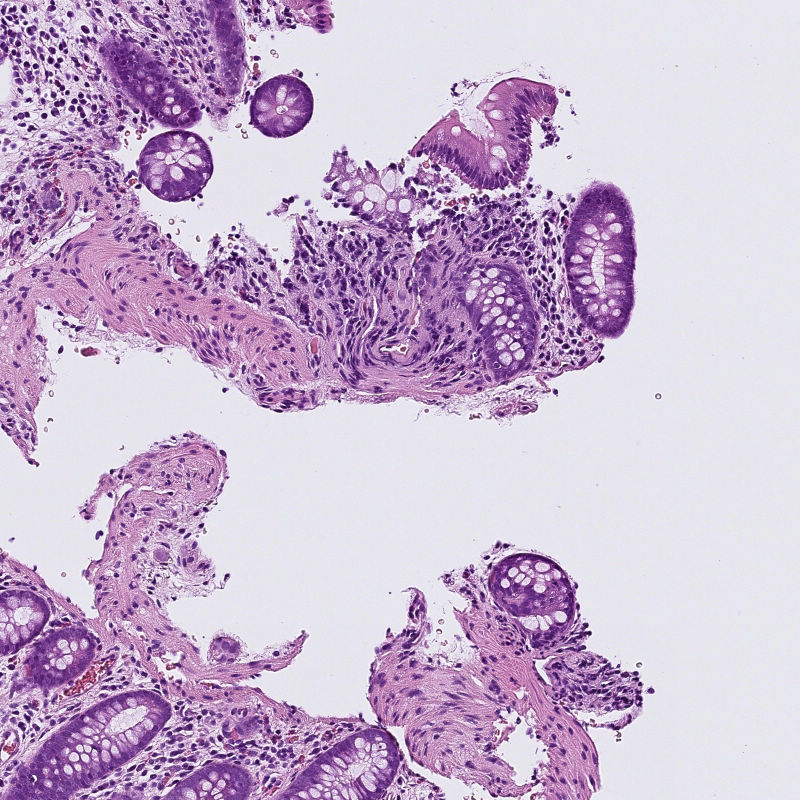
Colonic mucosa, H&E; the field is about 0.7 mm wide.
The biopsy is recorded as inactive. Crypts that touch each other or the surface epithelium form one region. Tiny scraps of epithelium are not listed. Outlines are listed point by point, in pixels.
Epithelium:
108,38 99,52 112,77 169,129 144,147 137,162 140,181 152,194 171,203 196,196 214,172 208,144 191,129 202,117 197,101 160,62 129,38
203,0 221,59 220,77 230,95 235,97 244,78 246,58 245,39 238,20 236,2
291,76 270,79 251,98 250,122 268,137 291,137 300,132 312,116 314,98 310,89
291,0 294,8 300,13 300,18 307,26 319,34 326,34 332,29 333,14 328,0
558,99 545,83 524,77 504,79 479,106 490,127 488,136 469,130 458,112 452,111 421,138 410,154 416,158 425,155 479,190 516,186 530,166 532,123 552,116
336,152 324,180 332,185 331,189 342,206 370,226 396,233 407,227 420,200 411,180 407,179 401,186 399,178 405,173 406,158 390,162 379,170 369,160 363,168 358,166 345,147
599,185 582,197 573,213 564,264 573,307 582,322 598,335 615,338 628,325 635,301 635,223 619,189
475,260 452,273 451,304 478,335 493,376 505,383 529,368 539,341 540,320 516,266 507,261
41,596 24,589 0,594 0,658 20,651 44,630 51,611
91,633 79,626 65,626 38,642 25,662 23,681 27,687 48,691 81,675 96,653
509,555 493,569 488,580 491,594 514,618 523,636 534,647 543,648 564,635 573,623 575,592 566,572 549,557 535,553
171,706 145,689 97,703 49,738 1,799 69,799 135,758 169,721; excluding 146,708 145,715 135,725 121,732 113,732 111,730 111,721 119,714 128,709 136,709 139,707
253,781 239,765 213,763 179,782 162,799 248,799
398,742 377,727 358,731 320,755 275,799 380,799 399,770
Epithelium makes up about 25% of the tissue, in 14 regions, 6 cut by the border.